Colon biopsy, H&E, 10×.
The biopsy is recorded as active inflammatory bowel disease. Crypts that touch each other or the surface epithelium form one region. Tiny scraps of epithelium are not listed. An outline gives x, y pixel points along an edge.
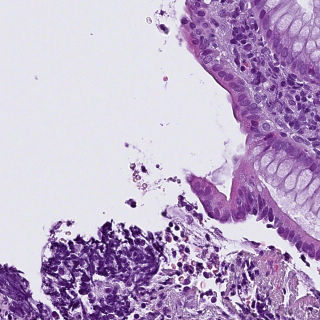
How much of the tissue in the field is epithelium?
About 30%.
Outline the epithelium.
(186, 0) (180, 29) (187, 46) (227, 93) (233, 117) (245, 136) (245, 152) (233, 171) (229, 194) (217, 183) (197, 176) (189, 180) (193, 192) (213, 219) (235, 224) (254, 216) (299, 253) (319, 262) (319, 239) (288, 213) (270, 190) (272, 186) (291, 197) (299, 208) (319, 217) (319, 159) (270, 130) (224, 55) (221, 24) (214, 13) (216, 0)
(250, 0) (277, 56) (319, 86) (319, 0) (312, 0) (309, 19) (297, 0)